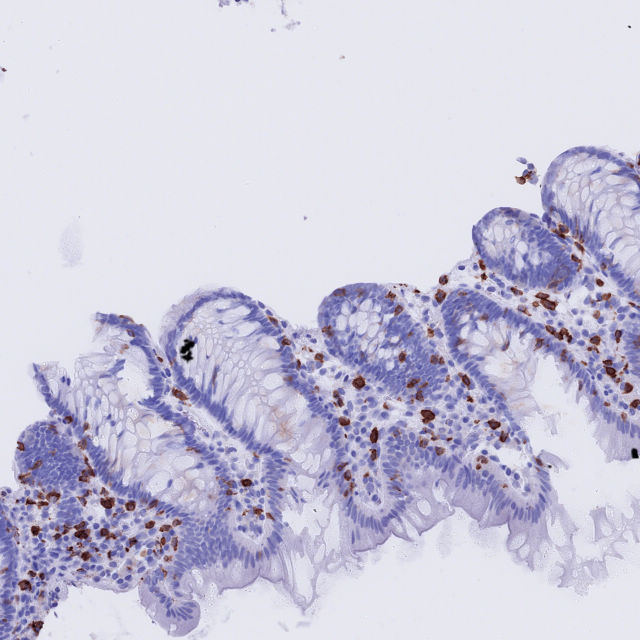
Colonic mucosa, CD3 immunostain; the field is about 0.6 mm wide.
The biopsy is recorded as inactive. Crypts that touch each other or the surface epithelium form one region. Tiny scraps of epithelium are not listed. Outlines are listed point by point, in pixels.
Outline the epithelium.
472,228 473,246 481,262 519,287 560,293 572,287 580,274 577,261 518,208 494,208
569,148 544,174 541,201 621,293 639,305 639,175 631,163 604,148
31,365 41,398 73,430 102,482 177,529 169,560 147,574 138,591 142,606 173,637 197,627 212,585 220,594 259,581 289,591 297,556 307,558 316,575 333,573 392,536 412,541 453,509 484,529 505,526 505,549 531,571 545,567 554,545 548,526 557,520 566,538 557,549 564,561 555,563 549,579 575,591 605,579 606,557 623,558 615,544 628,542 625,532 638,532 639,499 631,499 631,519 608,514 611,505 592,510 592,542 604,540 607,548 600,559 584,560 573,544 579,527 551,482 550,471 567,466 559,456 533,454 532,479 519,493 491,465 465,461 397,425 383,443 383,503 362,504 327,394 302,376 280,327 235,290 186,296 167,312 159,340 189,401 261,462 267,525 259,541 240,535 234,524 238,482 195,423 166,401 164,375 144,326 125,315 97,312 94,336 103,341 102,351 81,356 73,379 56,362; excluding 283,512 289,509 300,515 306,504 310,504 319,500 322,506 326,509 326,516 329,518 334,508 336,507 339,532 338,546 331,550 326,548 324,535 329,526 327,521 323,523 320,522 317,525 319,528 319,533 313,537 309,533 307,526 305,526 297,534 294,532 290,524 283,520; excluding 127,362 133,364 141,371 145,379 145,389 150,391 150,394 138,398 135,397 129,401 126,398 128,394 120,391 119,384 123,377 118,374 125,368
322,301 318,326 327,348 345,366 405,402 451,397 441,357 393,291 379,283 354,283
448,295 441,309 448,349 507,422 517,444 531,448 525,418 535,412 543,415 544,409 530,387 539,357 552,356 564,391 575,386 575,401 586,399 588,422 595,424 593,436 606,461 638,458 639,417 617,411 574,354 542,325 469,289
635,321 625,326 621,336 624,355 630,371 639,385 639,321
0,502 1,636 9,630 15,613 14,597 18,583 18,550 14,539 13,525 5,506
37,422 29,426 17,442 16,466 29,482 62,497 57,516 64,525 73,526 80,520 80,503 72,494 83,482 81,458 72,441 55,424
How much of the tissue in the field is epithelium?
About 65%.